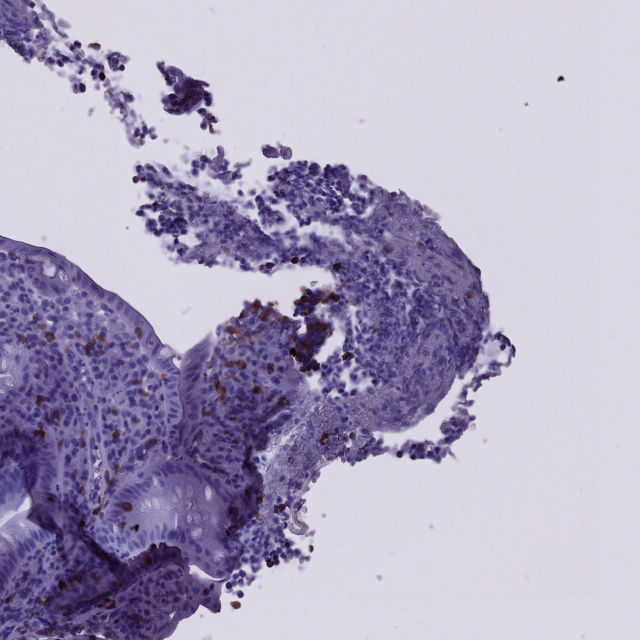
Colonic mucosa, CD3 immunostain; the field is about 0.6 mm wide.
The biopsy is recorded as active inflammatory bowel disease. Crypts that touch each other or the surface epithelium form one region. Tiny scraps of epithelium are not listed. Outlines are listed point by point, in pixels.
Epithelium:
0,235 0,251 19,261 28,280 41,294 59,297 69,287 77,286 103,300 165,378 167,448 174,458 149,465 112,492 99,520 97,537 103,544 120,551 137,551 156,542 172,543 189,563 205,574 191,572 179,608 143,637 76,635 43,639 164,639 200,607 219,613 225,577 240,561 241,513 234,494 218,479 180,458 190,447 201,424 206,387 204,374 215,343 214,336 208,333 181,353 165,343 141,313 64,256
11,337 0,337 0,415 29,394 35,375 27,352
35,428 0,435 0,596 58,527 57,447
Epithelium makes up about 20% of the tissue, in 3 regions, 3 cut by the border.